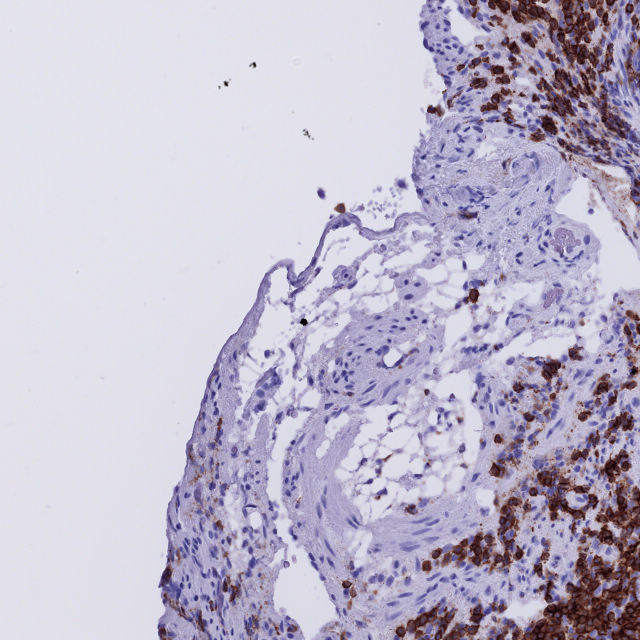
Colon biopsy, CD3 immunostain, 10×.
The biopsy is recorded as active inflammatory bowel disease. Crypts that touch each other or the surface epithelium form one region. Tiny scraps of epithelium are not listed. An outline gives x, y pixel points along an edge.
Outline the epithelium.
There is no epithelium in this field.